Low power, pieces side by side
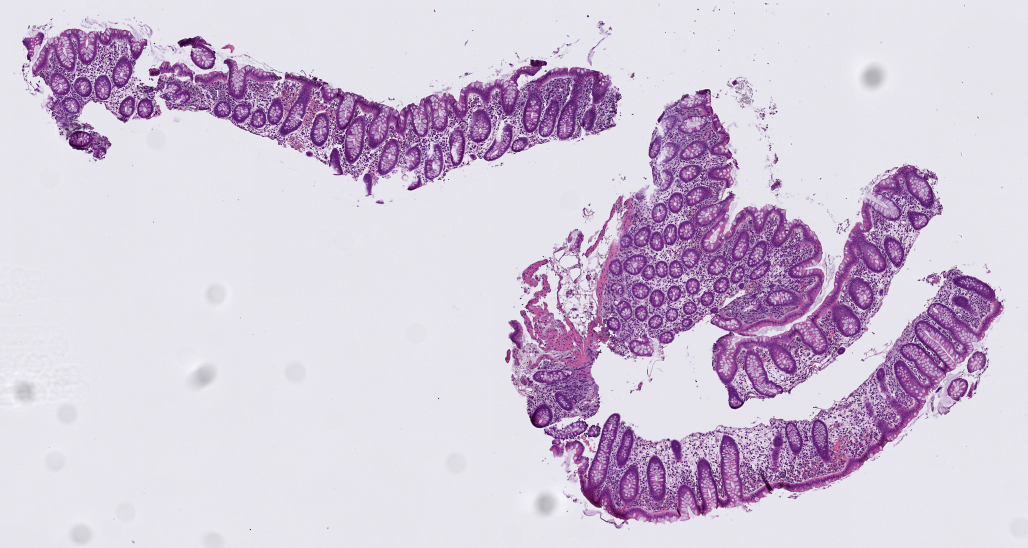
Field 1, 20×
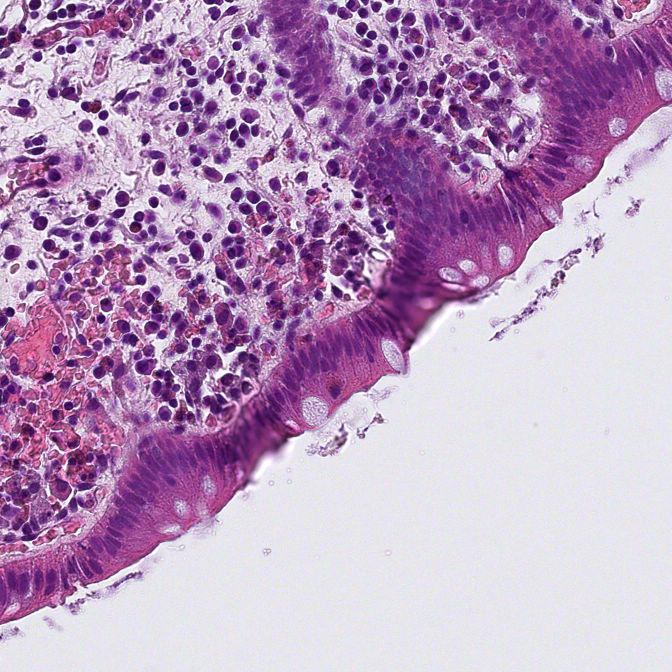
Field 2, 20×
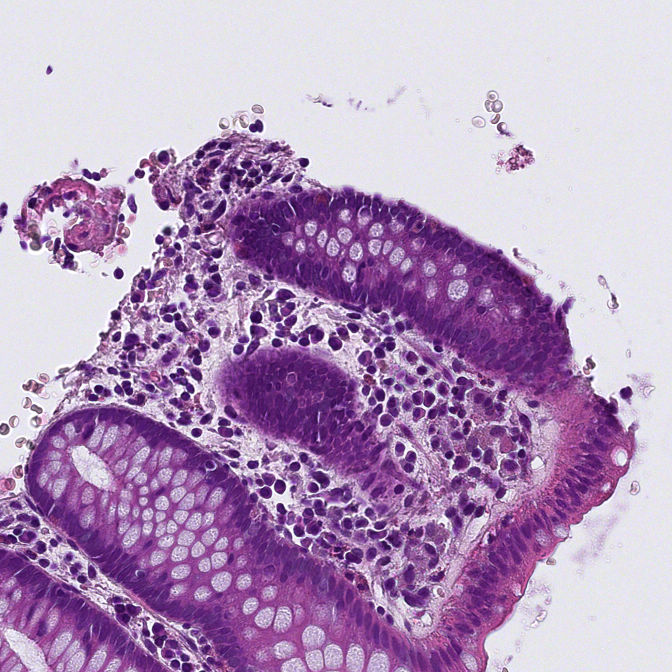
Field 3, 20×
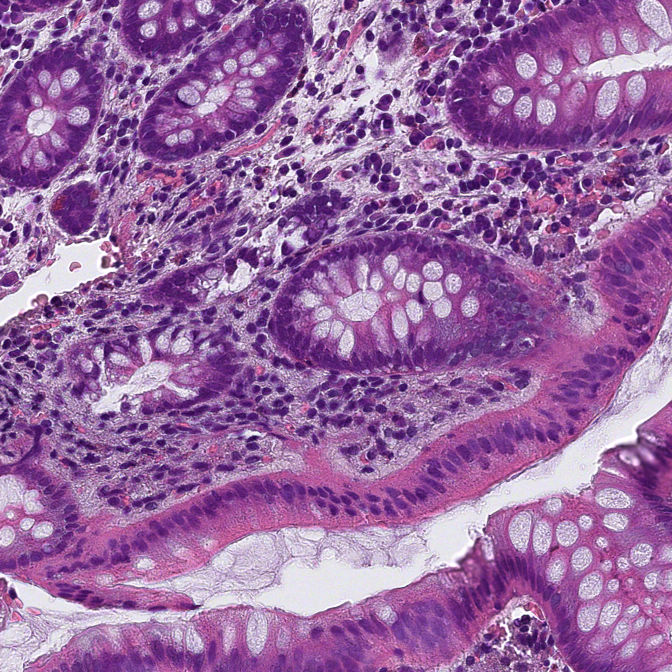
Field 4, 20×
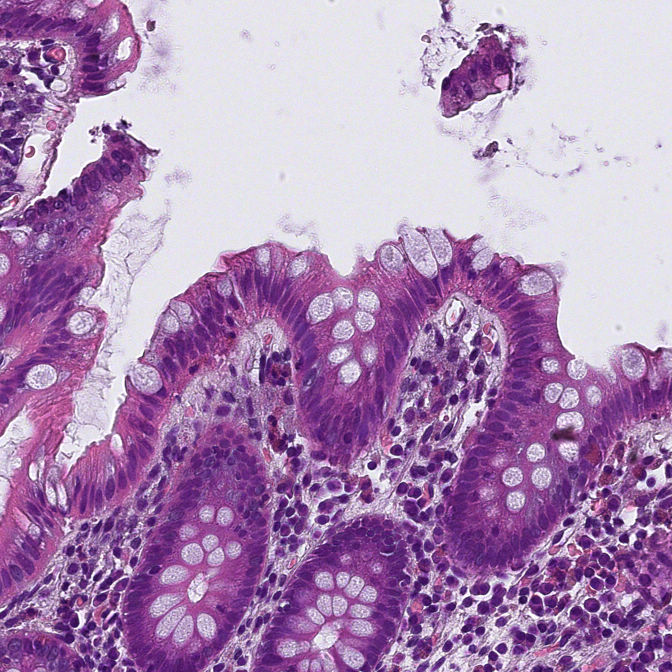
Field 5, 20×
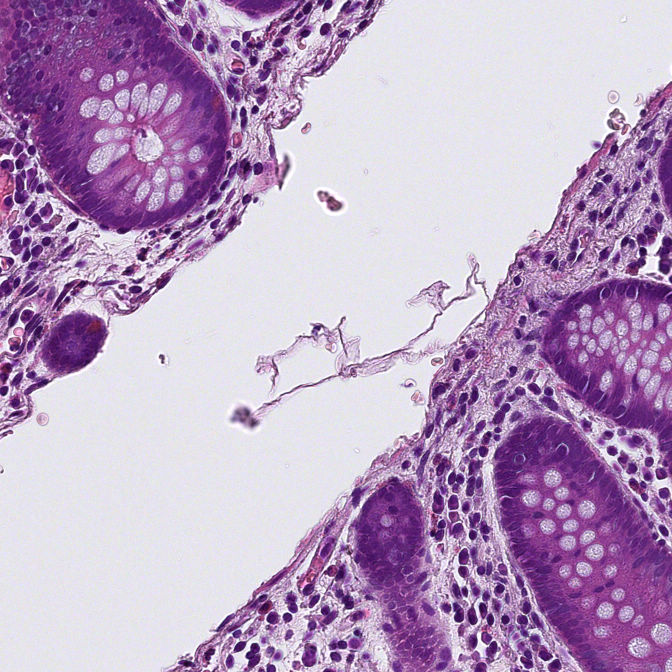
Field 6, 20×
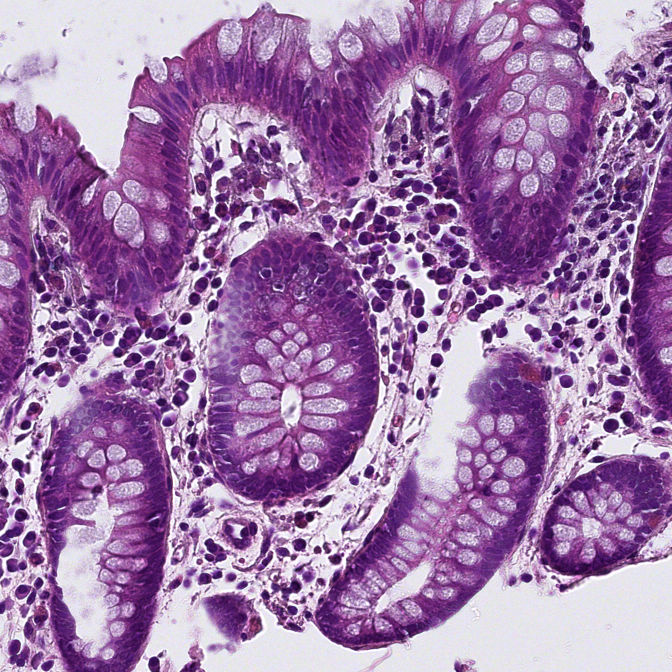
Colon biopsy, hematoxylin and eosin, low and high power.
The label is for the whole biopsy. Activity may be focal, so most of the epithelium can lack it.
Inactive: the epithelium is free of neutrophils.